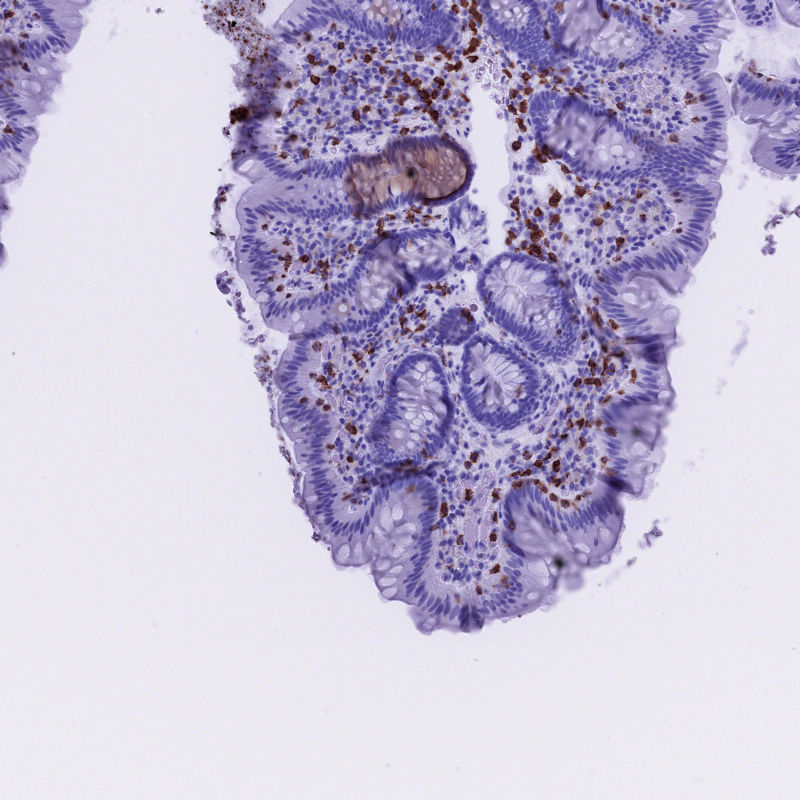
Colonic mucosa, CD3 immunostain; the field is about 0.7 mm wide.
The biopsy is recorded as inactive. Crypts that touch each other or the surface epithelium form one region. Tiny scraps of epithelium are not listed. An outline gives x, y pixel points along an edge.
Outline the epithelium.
95,0 21,0 40,29 0,39 0,270 7,260 1,232 11,212 8,186 21,179 40,137 38,117 47,113 62,84 65,58 78,43 85,13
799,0 671,0 679,19 670,26 608,0 480,1 489,35 539,73 565,60 611,73 667,73 684,91 687,126 665,141 574,94 546,89 529,103 544,156 586,181 657,183 677,224 600,269 591,284 634,364 628,389 595,422 596,485 568,500 529,479 516,483 501,504 501,562 464,590 435,570 441,495 425,473 456,418 445,368 418,351 391,372 366,437 379,483 370,503 355,508 337,472 337,423 314,389 325,343 377,328 423,283 480,269 477,291 497,325 564,363 582,345 574,296 555,269 529,255 504,252 485,262 488,214 463,200 476,167 446,134 401,136 375,152 303,163 278,149 273,128 306,43 345,27 377,43 439,53 459,30 443,0 293,0 249,60 229,156 247,183 234,205 233,253 265,327 287,338 273,371 275,416 300,469 299,504 333,565 367,569 380,598 403,603 421,634 474,634 521,618 612,560 626,529 623,499 648,495 676,406 668,366 681,344 680,314 670,300 683,295 713,239 728,123 752,129 756,166 779,178 799,175 799,82 744,70 729,83 717,71 722,43 737,23 771,33 782,21 799,30; excluding 450,206 443,227 425,226 378,234 364,246 342,278 319,290 293,294 282,283 289,257 272,234 272,227 278,221 327,225 369,220 415,205
450,310 427,337 441,346 463,350 460,390 469,413 495,431 518,429 529,420 539,401 537,371 510,348 478,334 476,322 465,309
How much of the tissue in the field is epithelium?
About 60%.